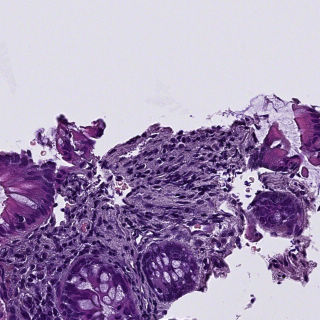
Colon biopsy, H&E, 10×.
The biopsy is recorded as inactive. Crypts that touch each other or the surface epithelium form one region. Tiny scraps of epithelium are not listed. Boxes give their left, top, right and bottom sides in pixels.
Epithelium:
left=53, top=115, right=106, bottom=167
left=293, top=100, right=319, bottom=167
left=0, top=152, right=68, bottom=250
left=142, top=241, right=199, bottom=303
left=245, top=191, right=306, bottom=242
left=251, top=129, right=302, bottom=172
left=58, top=256, right=141, bottom=319
Epithelium makes up about 30% of the tissue, in 7 regions, 3 cut by the border.